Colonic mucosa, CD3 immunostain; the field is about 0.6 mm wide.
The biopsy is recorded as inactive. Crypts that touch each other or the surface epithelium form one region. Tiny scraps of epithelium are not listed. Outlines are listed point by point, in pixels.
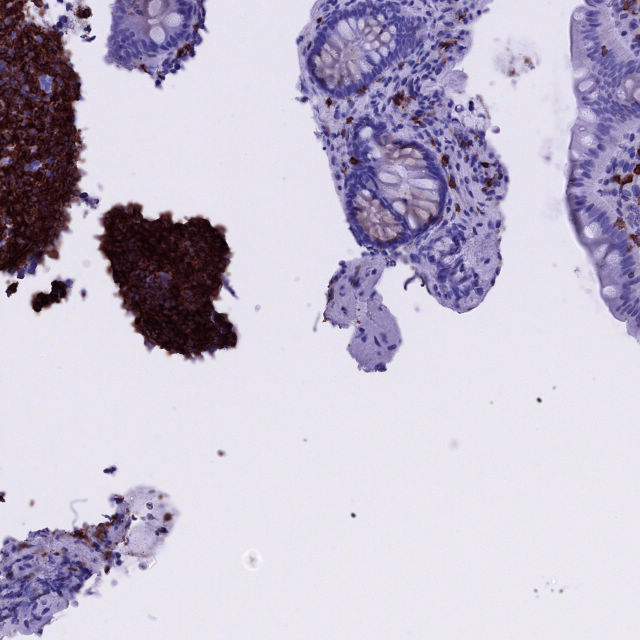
Epithelium:
(115, 0) (107, 55) (117, 66) (133, 68) (185, 40) (193, 19) (190, 0)
(419, 20) (391, 2) (364, 3) (328, 18) (316, 34) (305, 60) (306, 69) (318, 88) (331, 97) (361, 94) (417, 46) (422, 30)
(363, 117) (351, 133) (351, 170) (343, 208) (357, 241) (391, 249) (413, 241) (441, 221) (447, 180) (426, 147) (394, 135) (382, 122)
(582, 0) (569, 21) (576, 117) (567, 152) (565, 206) (594, 268) (602, 301) (639, 340) (638, 248) (596, 191) (608, 158) (639, 121) (639, 58) (615, 34) (610, 0)
(452, 227) (432, 239) (425, 247) (426, 258) (434, 266) (438, 281) (446, 288) (450, 287) (452, 280) (465, 270) (460, 234)
Epithelium makes up about 25% of the tissue, in 5 regions, 2 cut by the border.